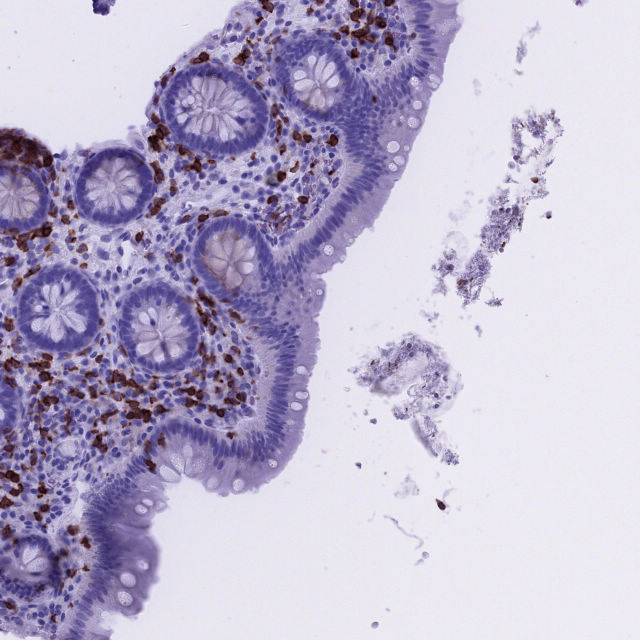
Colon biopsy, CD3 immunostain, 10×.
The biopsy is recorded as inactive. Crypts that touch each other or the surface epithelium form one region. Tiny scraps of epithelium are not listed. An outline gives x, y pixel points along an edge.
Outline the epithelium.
459,0 402,0 412,51 378,76 360,76 333,42 313,35 279,50 274,72 286,103 339,127 346,166 326,208 291,248 275,253 256,225 236,216 213,221 195,243 198,274 263,363 256,416 230,432 169,421 86,497 90,558 60,639 110,639 107,617 140,610 159,565 152,521 170,486 188,478 210,492 240,494 292,459 306,426 323,275 379,215 409,162 460,29
181,71 163,102 168,125 180,143 207,154 239,156 262,141 269,109 243,75 210,64
0,164 0,230 7,233 30,230 49,213 48,188 33,170
133,150 107,148 82,169 75,185 75,199 79,212 88,222 101,227 118,227 129,224 145,209 153,193 152,174 143,158
1,372 0,440 13,430 17,420 18,406 20,402 17,383 11,377
55,265 22,292 15,319 21,333 35,347 51,352 73,352 88,345 98,333 100,307 97,294 85,277 73,268
141,283 121,303 118,335 133,363 148,371 170,373 186,368 201,334 191,300 166,281
36,534 15,538 0,548 0,586 20,600 41,598 63,579 60,555 47,538
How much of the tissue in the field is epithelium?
About 45%.